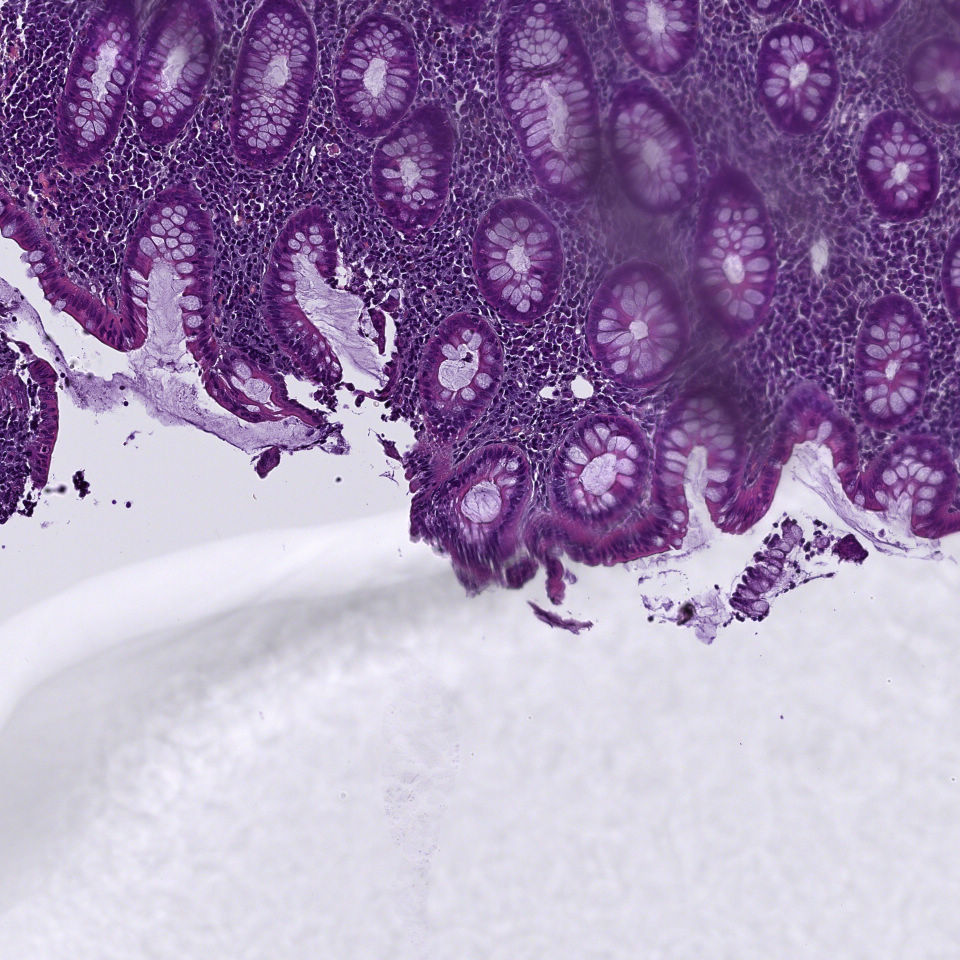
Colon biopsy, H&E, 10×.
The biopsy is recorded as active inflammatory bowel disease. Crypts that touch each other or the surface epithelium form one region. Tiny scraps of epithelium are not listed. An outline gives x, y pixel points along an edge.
Epithelium:
207,0 160,0 142,48 138,0 102,0 81,34 58,106 66,163 80,169 101,156 119,131 130,86 144,136 163,145 179,135 200,104 219,45
292,0 268,0 254,15 234,76 230,113 234,150 244,163 258,169 272,166 289,152 302,132 318,61 315,31
375,11 346,39 335,74 336,109 344,123 363,136 374,137 393,128 374,154 374,193 394,227 416,233 428,228 443,209 456,133 451,119 435,105 419,108 396,125 418,89 417,53 409,30 397,19
430,1 445,16 455,23 465,24 472,22 477,18 478,14 483,9 487,0 430,0
508,0 497,42 501,109 540,186 581,202 597,181 601,150 592,62 561,0
635,81 614,100 605,140 631,203 664,217 693,196 699,173 686,124 661,93
610,0 625,49 649,73 674,74 697,52 699,0
744,0 756,12 764,16 769,16 784,11 793,1 793,0
788,23 763,40 755,95 779,129 807,135 826,121 841,78 828,40 811,27
824,0 838,21 859,32 886,23 902,0
886,112 867,126 856,168 877,211 906,222 930,208 940,187 940,160 930,137 912,119
930,38 912,54 907,73 908,90 925,115 939,122 957,124 959,43 946,37
0,181 1,232 22,250 29,275 38,281 54,310 68,314 85,332 120,352 138,349 150,330 150,277 159,266 168,266 182,283 177,304 181,330 208,395 254,424 297,417 317,430 325,426 323,411 308,409 289,395 284,378 268,356 255,350 223,349 212,330 214,235 200,198 189,186 179,184 160,194 129,237 121,275 122,307 116,314 70,280 49,238 12,202
312,208 288,223 272,251 263,284 263,316 280,346 307,377 331,386 343,379 343,367 327,338 299,302 300,277 306,263 329,287 335,288 338,283 335,231 327,213
510,199 493,207 481,221 474,238 473,260 485,298 508,318 525,323 541,316 552,304 561,284 564,256 553,223 531,204
725,168 709,182 693,234 692,291 705,317 737,336 761,325 779,264 763,196 744,172
959,232 952,240 945,254 943,261 943,269 941,274 941,282 947,300 947,305 952,315 959,321
19,375 12,374 0,381 0,413 6,405 12,405 22,410 30,407 31,402 26,384
18,341 16,344 35,382 39,398 38,411 34,416 32,425 33,438 28,454 31,479 40,488 47,483 50,474 53,451 60,427 59,396 56,390 57,375 49,362 39,357 29,344
399,336 397,335 394,337 394,349 390,353 390,360 386,364 383,371 388,377 388,382 383,389 365,391 362,389 357,389 352,383 348,383 345,386 346,389 355,397 356,406 359,407 366,399 371,399 381,403 388,400 396,383 396,373 399,367 399,359 403,353 403,346
393,296 390,296 385,302 382,303 379,309 373,308 368,311 372,325 378,334 373,339 373,341 377,346 378,351 381,354 383,354 386,349 387,321 385,314 389,313 391,317 394,319 397,319 400,315 398,312 398,307 400,302 397,298
382,442 409,482 412,537 446,553 472,596 490,585 516,590 542,563 548,595 557,604 564,556 611,567 679,548 691,520 687,485 697,451 704,458 701,495 715,526 741,535 763,518 785,467 803,444 829,453 857,508 895,513 926,539 959,533 959,512 950,511 958,481 950,455 931,439 906,437 863,470 854,428 812,386 799,389 786,404 773,445 750,483 743,480 747,444 737,412 716,390 691,387 655,434 652,493 630,520 626,516 647,483 648,445 627,419 591,416 556,455 550,477 553,513 538,514 529,464 510,446 477,450 451,467 451,447 489,404 504,369 489,325 464,313 439,329 421,362 418,384 428,439 402,454 393,441
641,260 607,278 586,328 605,374 630,389 664,380 681,363 689,343 689,322 674,282
900,296 872,307 856,346 855,400 865,420 881,429 903,423 916,411 929,381 928,334 911,303
788,523 770,540 766,550 756,558 754,565 746,570 730,601 731,608 741,610 756,620 762,619 770,608 768,594 785,575 789,555 798,542 795,529
833,549 833,552 841,559 848,561 853,560 859,563 868,556 868,553 852,534 841,539
Epithelium makes up about 45% of the tissue, in 26 regions, 12 cut by the border.